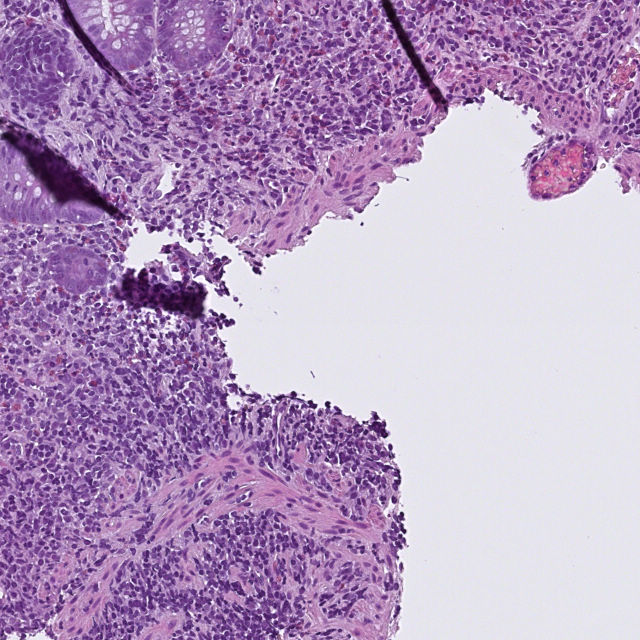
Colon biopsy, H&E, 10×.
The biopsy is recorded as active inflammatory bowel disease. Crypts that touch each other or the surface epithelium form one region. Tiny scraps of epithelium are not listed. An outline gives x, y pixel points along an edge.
Epithelium:
21,29 0,50 2,80 22,106 57,110 77,68 77,58 54,34 37,26
56,0 90,55 113,72 140,67 156,44 180,71 200,69 233,34 230,0
0,134 0,224 93,223 102,215 102,199 63,157 28,135
50,256 48,267 56,283 68,290 82,293 101,286 106,281 108,274 106,263 89,249 69,246 59,249
Epithelium makes up about 10% of the tissue, in 4 regions, 3 cut by the border.